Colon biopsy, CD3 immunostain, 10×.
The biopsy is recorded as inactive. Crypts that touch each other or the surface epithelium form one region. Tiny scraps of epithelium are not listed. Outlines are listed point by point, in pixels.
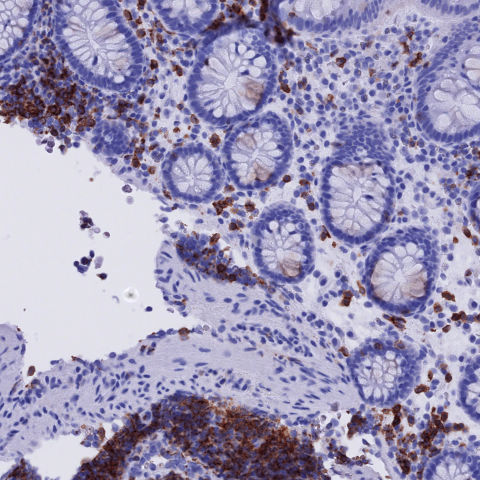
Epithelium:
40,0 0,0 0,62 27,42 36,22
54,0 53,30 70,66 101,88 122,90 133,85 146,69 146,55 116,1
94,127 90,133 90,143 96,153 102,156 118,156 127,151 130,146 130,139 122,127 106,121 102,121
152,0 163,21 181,34 200,31 218,9 218,0
245,17 209,32 196,56 187,93 192,109 205,122 218,127 238,125 223,146 225,168 238,188 262,192 287,174 293,140 280,116 260,114 275,90 278,66 264,25
270,0 276,18 311,34 366,31 407,6 451,20 448,33 420,66 415,116 440,143 479,135 479,0 341,0 320,20 311,13 312,0
372,121 359,122 338,136 321,173 322,219 336,238 349,244 375,237 394,210 395,151 384,129
175,148 163,163 161,176 165,185 177,199 208,203 221,188 223,180 216,156 199,144
280,204 263,214 252,229 253,260 259,271 274,282 297,284 313,270 315,244 303,214 294,206
416,228 388,237 365,264 361,279 366,293 385,311 408,315 423,306 433,291 439,264 437,247
377,339 354,352 348,372 362,401 389,407 412,391 422,372 421,357 404,342
479,355 466,366 458,384 459,403 466,414 479,423
424,473 424,479 479,479 479,456 470,449 446,449 429,463
Epithelium makes up about 30% of the tissue, in 13 regions, 6 cut by the border.